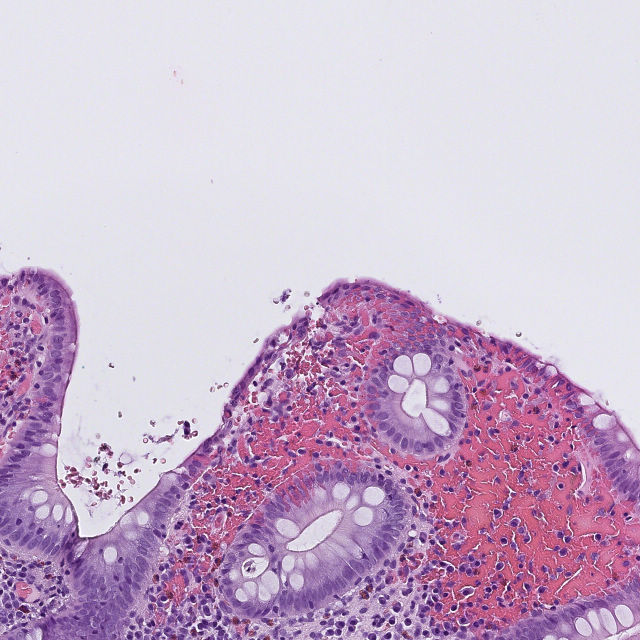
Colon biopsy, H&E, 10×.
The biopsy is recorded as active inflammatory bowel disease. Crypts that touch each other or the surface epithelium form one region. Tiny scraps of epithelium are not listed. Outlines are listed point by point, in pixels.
Epithelium:
0,274 0,303 23,294 48,318 33,405 0,456 0,535 26,554 64,566 72,585 60,613 0,639 118,639 121,620 148,584 171,517 209,465 217,436 165,472 109,532 81,536 75,508 57,487 59,417 79,345 77,308 64,282 46,269
417,331 376,354 360,397 368,419 389,444 409,457 424,458 456,440 469,409 465,380 444,340 434,332; excluding 391,379 402,378 409,385 413,385 415,381 420,382 425,387 425,407 445,422 446,430 443,432 436,430 422,413 417,416 411,415 403,406 407,392 395,389 391,385
502,341 499,350 538,385 573,425 605,488 639,518 639,445 619,417 554,364 511,341
402,489 361,461 322,460 300,470 228,546 223,595 259,621 336,600 396,547 410,515; excluding 340,513 331,532 314,547 306,550 292,550 288,547 289,543 298,538 319,518 331,512
639,564 612,586 593,588 554,612 521,618 473,639 639,639
Epithelium makes up about 35% of the tissue, in 5 regions, 3 cut by the border.